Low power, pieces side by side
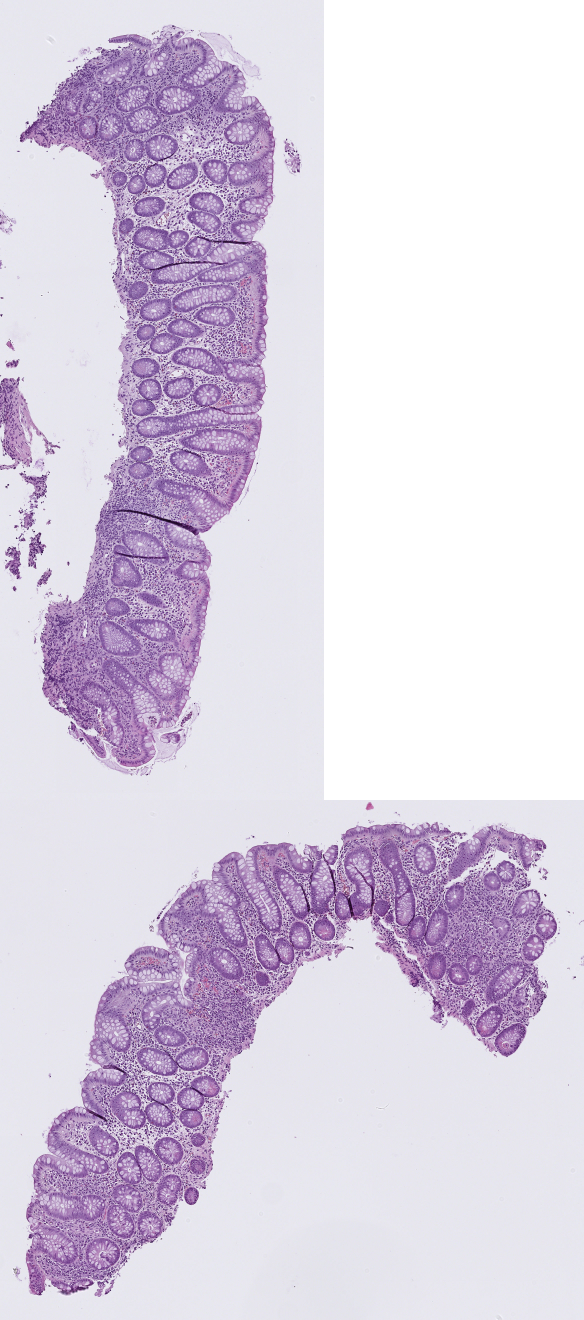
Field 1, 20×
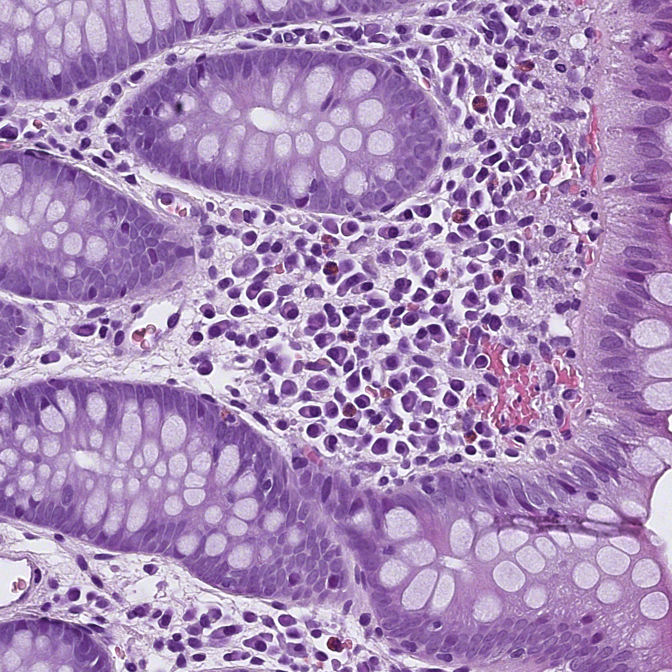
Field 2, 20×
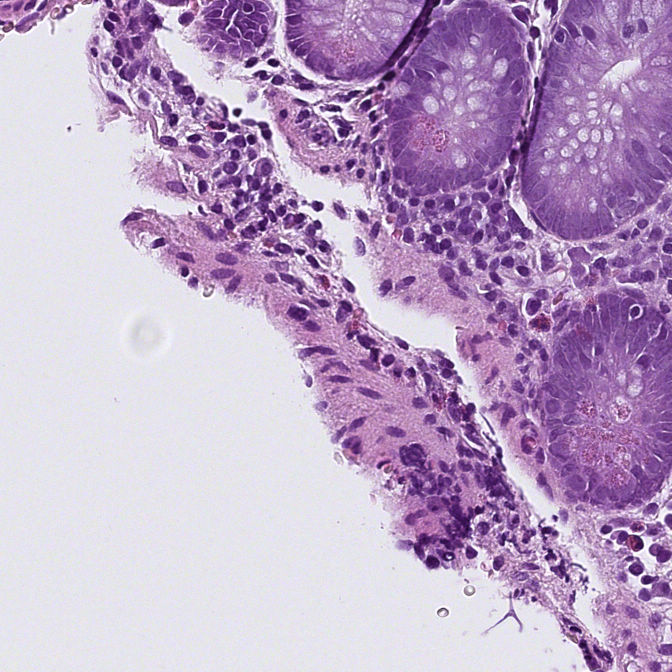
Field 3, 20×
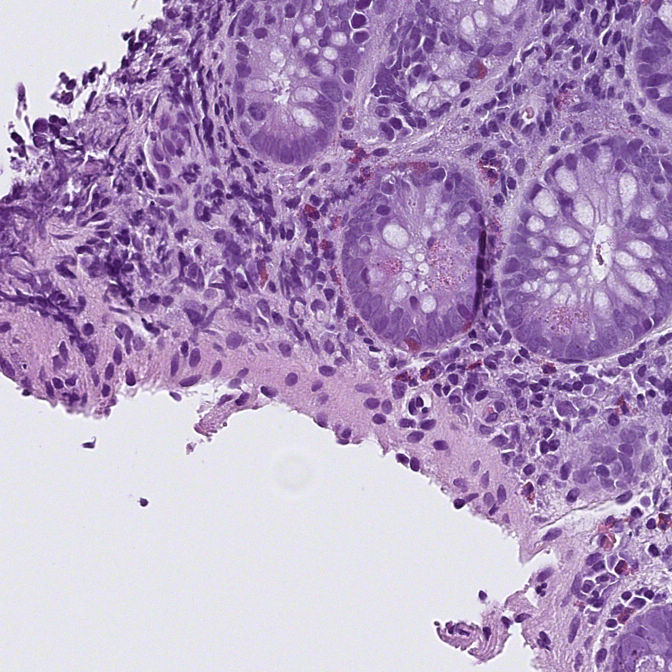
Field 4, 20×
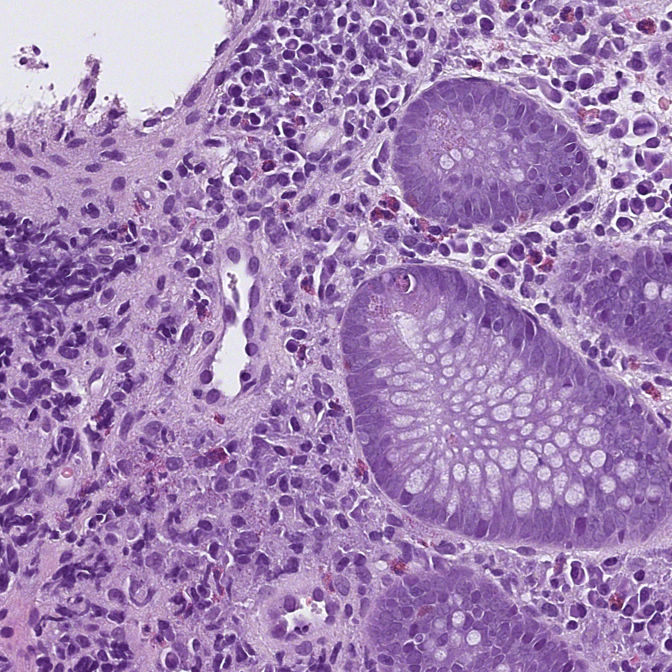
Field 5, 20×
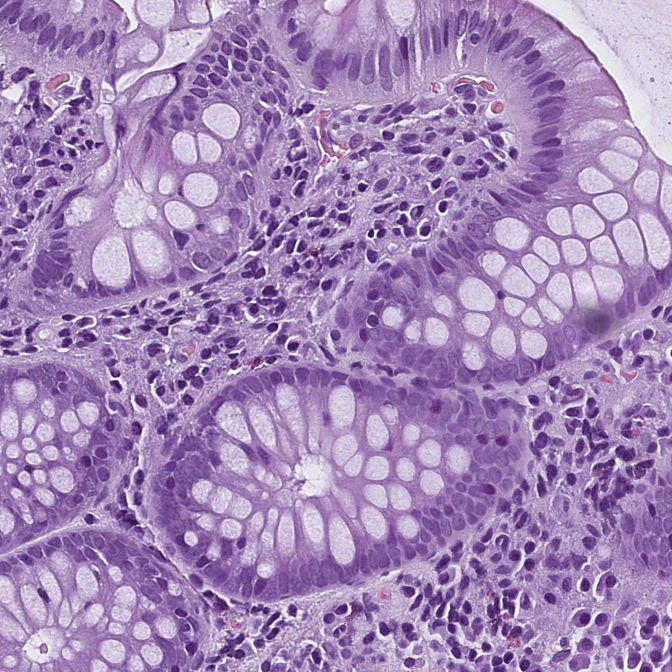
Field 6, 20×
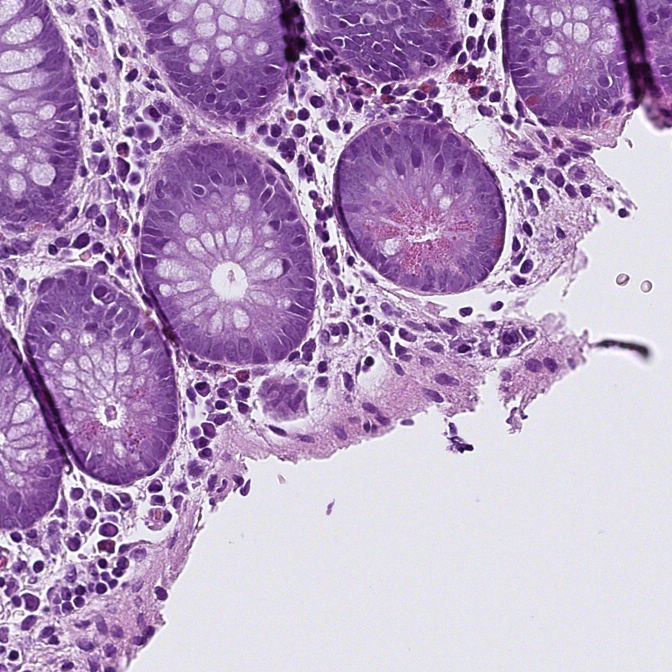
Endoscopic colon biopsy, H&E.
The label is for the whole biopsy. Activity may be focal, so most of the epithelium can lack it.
Colonic mucosa without active inflammation.